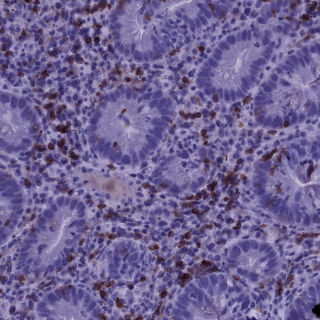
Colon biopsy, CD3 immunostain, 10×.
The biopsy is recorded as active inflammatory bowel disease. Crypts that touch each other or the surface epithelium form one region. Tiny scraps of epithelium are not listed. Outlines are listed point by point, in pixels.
Epithelium:
0,92 0,148 8,153 27,150 40,134 38,116 26,99
154,79 134,79 98,101 88,122 87,135 90,146 102,158 136,167 144,164 164,140 175,108
109,36 124,56 156,61 191,43 240,0 120,0 108,17
270,29 251,26 231,34 219,43 198,73 198,87 215,101 233,102 244,99 259,80 276,49 274,34
319,40 290,53 260,87 253,105 259,125 288,128 319,117
0,171 0,247 19,225 25,203 25,196 20,185 10,175
82,201 63,196 38,217 17,249 16,268 21,274 38,279 62,270 75,259 88,232 88,214
128,241 118,243 107,255 107,271 113,279 131,279 138,276 145,266 144,254 137,246
154,172 154,181 159,188 172,195 191,194 205,180 203,175 197,173 192,163 175,158 167,158
230,250 227,257 228,268 252,283 271,283 278,274 279,257 267,242 241,241
319,137 267,153 254,167 252,190 258,204 286,224 319,225
37,307 40,319 108,319 97,301 76,286 56,289
170,318 258,319 252,315 255,303 250,294 220,274 193,279 177,300
319,277 313,280 290,306 286,319 319,319
Epithelium makes up about 40% of the tissue, in 14 regions, 8 cut by the border.